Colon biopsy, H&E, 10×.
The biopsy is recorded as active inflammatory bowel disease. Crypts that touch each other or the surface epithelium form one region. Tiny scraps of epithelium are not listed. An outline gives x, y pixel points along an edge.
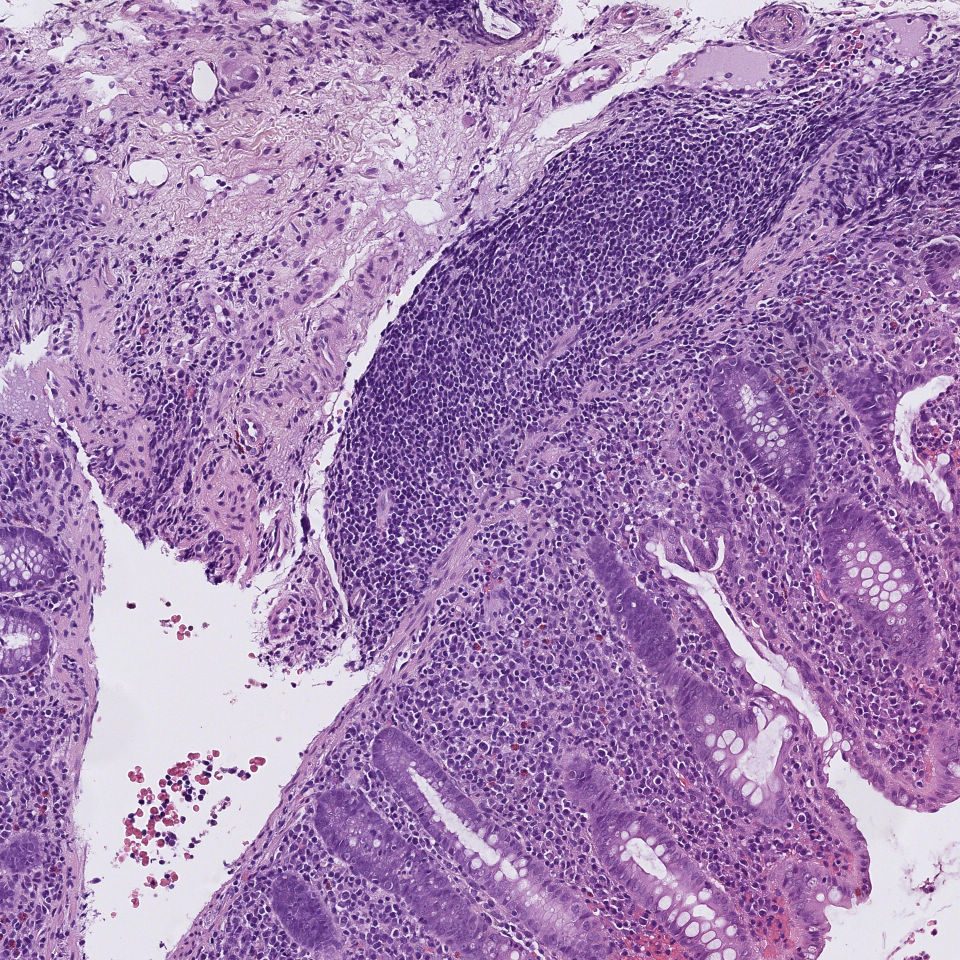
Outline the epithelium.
947,237 927,248 920,260 929,289 959,312 959,240
724,360 713,373 716,406 768,490 814,517 836,601 898,662 915,671 927,668 938,646 934,615 910,553 874,511 843,497 821,498 810,442 775,380 751,360
831,369 826,375 827,381 859,418 873,444 873,453 884,466 895,490 932,517 946,520 959,513 956,462 951,458 945,463 933,462 935,474 949,494 947,500 938,498 926,482 903,475 895,431 896,410 901,399 934,378 952,376 953,367 944,364 907,370 860,363
712,477 701,490 707,509 703,540 660,519 640,532 637,549 702,621 719,659 743,689 742,707 676,663 676,636 668,617 635,583 611,544 599,538 591,543 590,566 636,656 673,699 700,760 745,816 772,826 788,820 792,814 787,768 803,752 812,753 818,784 848,847 849,871 838,873 815,864 784,866 778,880 794,920 793,938 784,953 757,950 728,897 664,827 628,808 592,763 573,762 566,769 565,787 589,815 600,862 690,959 818,959 830,927 826,909 859,905 873,887 866,839 828,784 824,769 839,752 893,804 935,813 959,798 959,729 937,733 934,771 920,787 902,784 882,766 820,676 787,642 782,626 739,583 738,533 724,484; excluding 632,839 642,840 665,867 667,873 665,878 659,879 648,873 634,859 628,850 628,843; excluding 782,716 786,723 776,765 766,781 760,783 750,778 741,768 741,759 761,733; excluding 658,545 664,551 668,562 691,573 707,573 714,576 726,601 748,634 773,654 781,656 787,665 795,670 804,690 826,722 827,733 824,736 816,734 808,718 787,697 759,683 752,676 745,660 733,649 697,586 674,575 669,567 660,563 656,553
0,603 0,677 30,670 46,657 51,630 36,612
0,526 0,594 40,591 54,585 66,572 67,564 53,540 29,527
948,539 943,546 943,556 951,566 951,576 959,594 959,542
375,738 375,767 411,809 441,858 453,861 558,956 606,959 611,950 607,922 559,884 511,832 482,813 406,734 386,728; excluding 416,776 424,779 429,788 439,798 441,804 456,817 465,829 480,840 498,857 495,862 489,863 478,851 470,850 462,842 458,834 446,825 439,816 437,810 430,802 427,795 414,778
32,834 24,834 16,838 0,852 0,862 6,869 22,873 41,863 43,858 41,844
277,881 271,891 272,907 289,933 309,949 332,951 338,945 338,934 319,896 295,876
318,799 314,824 331,851 382,889 401,897 419,922 464,959 542,959 479,917 426,854 363,798 333,789
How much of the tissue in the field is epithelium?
About 15%.